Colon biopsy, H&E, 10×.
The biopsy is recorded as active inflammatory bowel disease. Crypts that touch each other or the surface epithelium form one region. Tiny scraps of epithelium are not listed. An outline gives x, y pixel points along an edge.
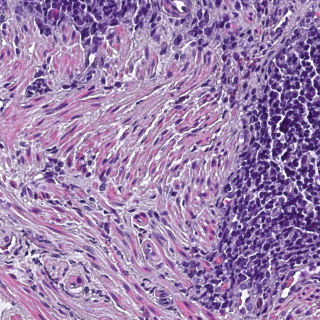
There is no epithelium in this field.